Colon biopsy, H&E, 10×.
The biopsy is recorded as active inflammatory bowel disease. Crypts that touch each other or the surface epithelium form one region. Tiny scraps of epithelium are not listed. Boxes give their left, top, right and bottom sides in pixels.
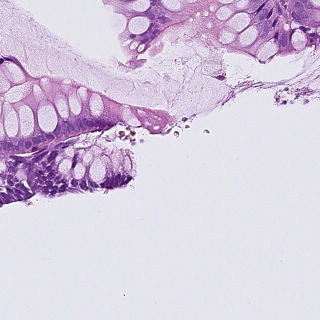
Epithelium:
left=0, top=56, right=177, bottom=207
left=108, top=0, right=319, bottom=56
Epithelium makes up about 50% of the tissue, in 2 regions, 2 cut by the border.